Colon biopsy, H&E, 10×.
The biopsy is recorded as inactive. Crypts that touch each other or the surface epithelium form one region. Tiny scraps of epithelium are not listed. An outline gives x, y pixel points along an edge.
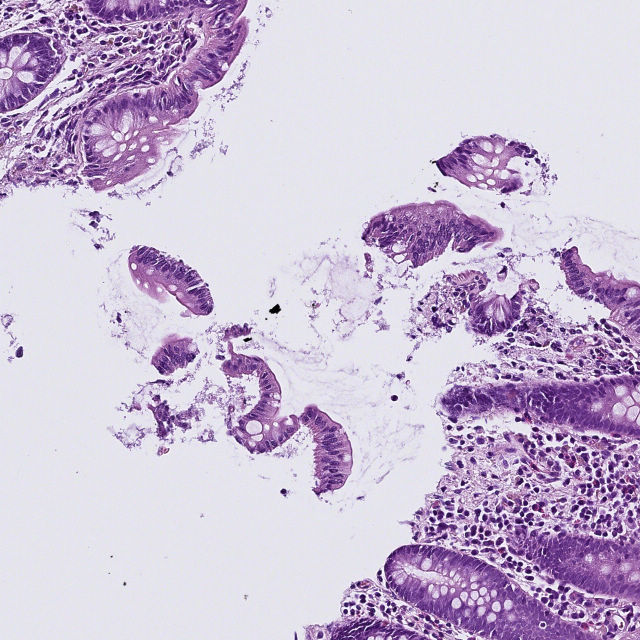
Epithelium:
42,36 15,33 0,39 0,114 24,107 47,88 59,70 55,54
248,0 85,0 92,14 110,23 160,21 196,13 204,24 202,46 166,85 115,96 83,115 79,132 86,162 84,173 97,192 149,170 170,128 189,118 197,108 198,90 223,79 249,31 242,15
132,250 128,268 141,291 152,298 168,293 197,316 212,312 210,290 196,271 151,247 136,246
497,236 486,221 467,215 446,201 395,207 373,219 369,229 389,258 401,258 417,267 441,255 448,247 466,253 476,246 491,243
437,164 443,175 468,187 508,193 521,183 519,173 508,163 520,156 522,149 501,136 478,136 466,140
564,250 561,268 569,288 582,299 601,303 613,320 639,344 639,284 617,279 604,271 593,271 582,261 577,249
190,338 178,335 170,336 155,353 150,364 159,374 164,376 171,375 177,369 186,367 194,361 198,354 198,350
229,326 223,334 229,358 223,363 222,369 233,378 244,375 255,377 259,390 258,403 239,421 238,441 254,454 266,454 306,428 315,444 313,462 318,481 316,491 323,494 339,489 346,482 354,463 352,445 345,431 313,405 300,414 281,416 282,390 272,370 261,358 238,354 234,350 232,339 247,336 251,329 246,324
639,439 639,375 602,378 588,384 541,382 464,387 450,392 442,401 444,408 455,418 477,416 503,407 514,410 531,401 546,422 580,431
444,277 445,284 465,301 469,309 469,323 476,333 487,337 501,334 511,328 520,317 524,304 521,293 510,297 504,294 482,297 481,292 488,282 482,273 476,271 448,273
164,402 160,403 151,410 158,425 157,434 159,437 165,437 171,431 173,423 177,420 175,416 170,414 169,407
336,639 430,639 400,625 381,620 345,625 339,629
384,566 386,581 400,599 486,639 603,639 558,618 500,570 438,545 409,544 395,550
514,534 520,555 558,580 639,608 639,544 565,533
Epithelium makes up about 40% of the tissue, in 14 regions, 7 cut by the border.